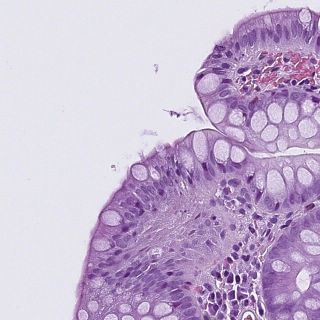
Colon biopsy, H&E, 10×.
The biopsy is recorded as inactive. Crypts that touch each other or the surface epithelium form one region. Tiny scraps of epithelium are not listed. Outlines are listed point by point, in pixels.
Epithelium:
(318, 11) (264, 12) (215, 45) (194, 82) (211, 126) (131, 165) (90, 237) (74, 319) (203, 319) (194, 277) (239, 235) (219, 189) (237, 187) (275, 214) (319, 196) (319, 154) (274, 155) (280, 141) (319, 148) (319, 96) (290, 88) (244, 97) (233, 81) (249, 52) (302, 47) (319, 56)
(319, 207) (294, 222) (265, 258) (261, 286) (268, 319) (319, 319)
Epithelium makes up about 75% of the tissue, in 2 regions, 2 cut by the border.